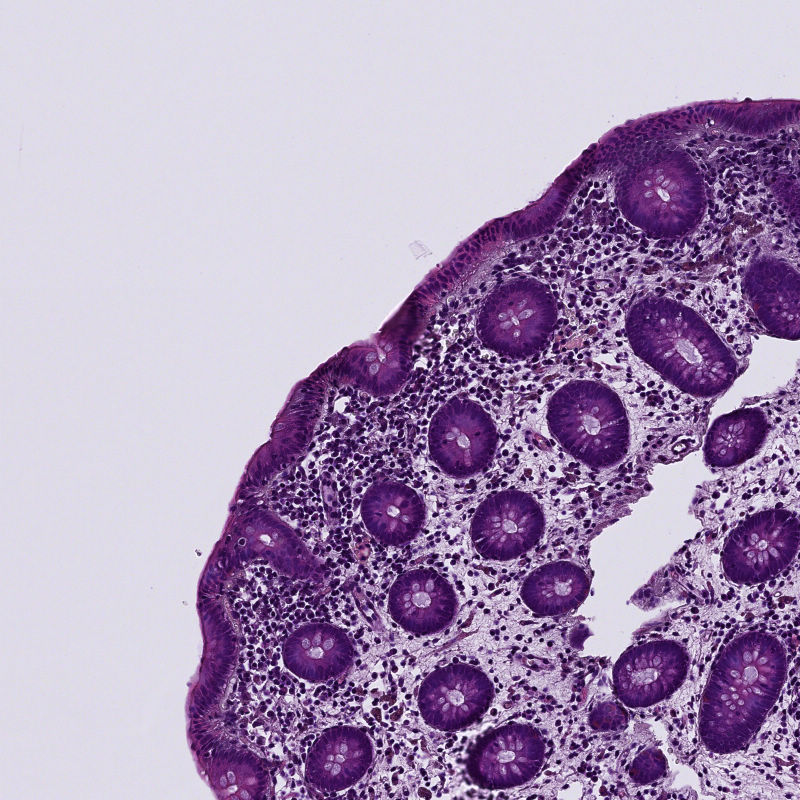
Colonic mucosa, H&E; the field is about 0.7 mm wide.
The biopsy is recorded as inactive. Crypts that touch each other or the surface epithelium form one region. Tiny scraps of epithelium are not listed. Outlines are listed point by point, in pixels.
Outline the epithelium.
799,100 708,100 615,128 589,147 538,200 488,222 461,242 372,339 352,345 351,352 340,352 292,389 268,441 245,468 230,517 197,587 203,648 185,716 190,749 217,799 268,799 271,781 266,764 238,746 220,726 221,704 239,654 223,593 232,577 252,562 270,564 303,580 324,578 324,564 268,509 262,492 306,452 328,391 357,386 378,397 396,392 410,374 415,344 437,307 507,245 553,228 589,179 611,178 625,217 654,238 674,240 691,234 703,218 707,200 703,177 682,148 684,138 712,132 756,137 799,127
776,174 769,181 769,188 784,211 799,227 799,183 786,174
534,279 514,279 497,287 478,313 477,330 485,345 505,357 522,360 538,354 555,328 558,310 554,298
570,382 548,403 551,433 570,455 589,467 614,466 625,457 631,442 631,426 621,399 598,381
631,309 625,322 629,344 665,380 699,398 723,394 738,375 737,362 697,312 659,297 642,299
753,260 742,288 755,313 771,335 799,340 799,273 771,256
383,482 365,494 361,516 370,533 396,547 414,540 424,530 428,513 415,491 399,482
454,399 431,422 429,452 447,475 464,479 489,466 499,436 494,421 479,404
526,493 502,491 478,508 469,532 473,546 482,556 509,561 530,551 542,538 545,515
765,414 758,408 740,408 719,417 705,439 706,461 726,469 752,459 764,446 770,430
793,513 770,508 743,521 729,535 722,552 727,577 751,585 786,568 799,550 799,520
328,623 312,623 300,627 287,639 283,647 283,657 287,667 297,676 313,683 320,683 346,673 353,665 356,655 354,646 340,628
407,572 389,593 388,609 393,619 419,636 433,636 447,629 455,620 459,606 451,584 431,569
581,567 567,561 540,567 525,580 521,591 523,601 542,617 560,617 577,609 591,588
769,634 742,635 712,667 702,695 699,735 714,752 728,755 745,747 780,695 788,663 784,648
362,730 336,726 315,743 306,763 306,775 313,785 325,791 337,791 357,783 366,774 374,749
464,663 436,670 418,691 423,718 440,730 454,732 477,723 494,699 495,690 487,675
537,730 528,724 509,723 487,732 467,759 474,782 484,789 506,790 531,781 545,759 546,748
684,647 661,640 628,649 612,671 612,690 618,701 600,702 589,715 591,727 604,733 620,730 630,718 626,706 642,709 670,698 689,671 690,658
656,748 650,748 642,752 631,764 629,774 634,782 645,786 662,778 666,773 668,762
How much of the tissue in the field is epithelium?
About 40%.